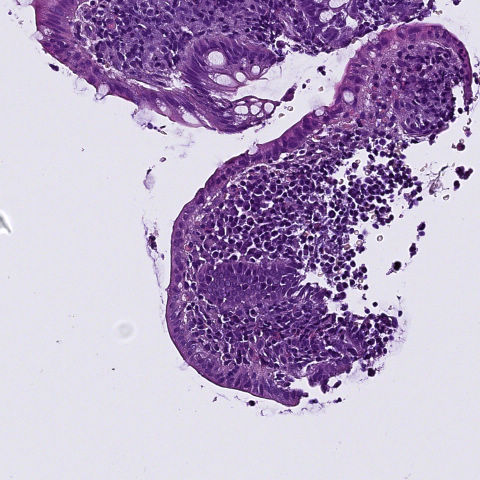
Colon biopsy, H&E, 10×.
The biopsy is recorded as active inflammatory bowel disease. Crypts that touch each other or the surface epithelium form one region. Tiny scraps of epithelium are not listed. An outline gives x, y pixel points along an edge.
Epithelium makes up about 30% of the tissue, in 4 regions, 2 cut by the border.
Epithelium:
33,2 36,38 44,51 109,95 190,128 211,127 229,135 261,125 274,112 268,99 236,96 240,88 260,80 277,62 277,57 266,49 221,35 206,37 188,51 181,67 180,88 154,90 111,78 77,46 74,19 79,7 90,0
438,24 404,25 385,31 363,44 349,61 330,103 317,106 279,137 265,143 256,143 245,152 229,158 183,208 170,236 170,273 165,319 172,342 183,359 201,376 222,388 245,392 288,407 297,405 305,396 303,390 292,388 283,379 254,368 224,361 206,351 193,333 186,316 187,233 208,199 251,166 277,160 282,155 297,150 314,133 343,116 355,113 364,99 368,77 384,54 393,48 436,43 453,51 461,67 463,102 469,106 474,100 474,76 470,56 465,45
294,0 306,14 315,34 338,47 344,47 357,29 360,16 355,0 338,7 331,7 330,0
301,267 294,258 261,264 229,262 204,269 198,283 208,299 221,307 293,299 299,292